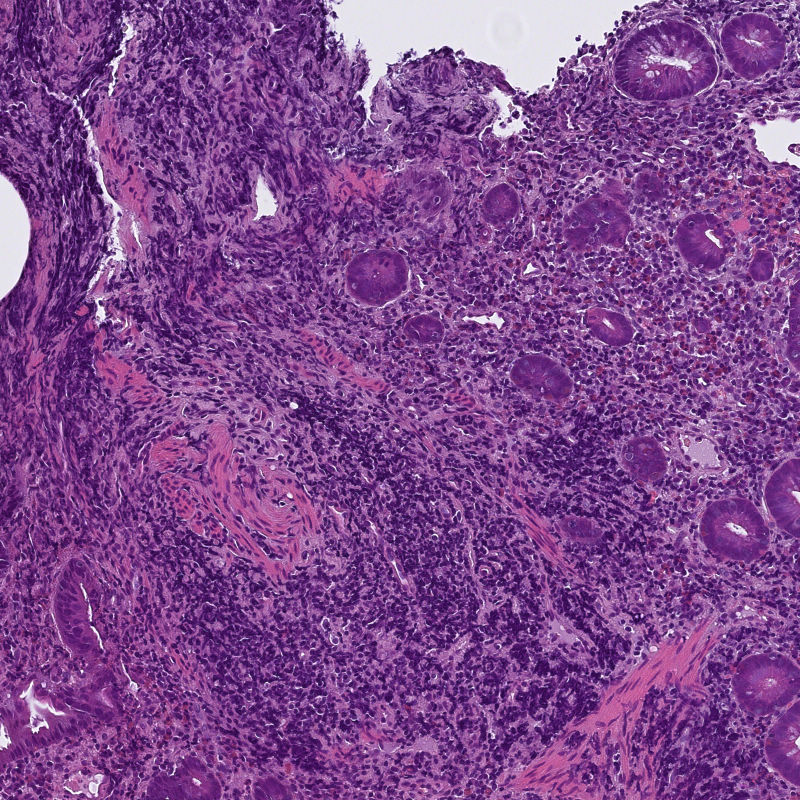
Colon biopsy, H&E, 10×.
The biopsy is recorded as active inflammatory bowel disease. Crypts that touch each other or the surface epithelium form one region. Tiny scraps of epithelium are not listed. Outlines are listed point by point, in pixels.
Epithelium makes up about 10% of the tissue, in 23 regions, 8 cut by the border.
Epithelium:
700,32 674,20 639,30 614,59 617,85 634,99 653,103 677,102 705,89 718,67 711,46
758,14 747,14 733,20 722,34 722,46 730,64 748,79 761,76 778,66 787,45 775,23
393,251 371,250 358,255 350,263 346,284 354,297 370,305 379,305 395,298 404,289 408,270 403,258
404,172 398,184 411,196 422,201 422,210 426,214 432,215 447,205 451,190 442,174 425,166
506,184 494,187 484,198 482,206 484,219 496,227 513,222 518,216 521,205 518,194
620,182 605,179 589,199 567,217 563,230 573,248 579,251 613,250 625,243 631,227 632,201
640,173 635,182 638,190 651,200 660,200 664,196 664,184 660,177 652,171 644,171
688,216 682,221 676,235 676,244 687,262 696,267 719,268 727,261 733,249 734,240 729,230 712,214 697,213
766,252 759,253 749,268 750,275 758,281 768,278 772,274 774,268 774,259
406,325 405,333 408,338 420,345 438,343 443,337 445,329 442,322 431,315 421,315 412,319
515,364 511,377 516,385 527,394 538,399 548,399 556,402 569,396 572,387 571,380 565,371 551,359 539,354 532,354 523,357
585,312 584,322 597,339 613,347 623,346 632,339 634,329 630,320 617,311 597,306
799,280 791,290 786,355 799,371
20,464 17,464 11,472 5,491 5,498 0,508 0,524 14,515 26,501 25,472
640,437 626,445 623,450 623,462 633,477 647,483 665,472 667,459 656,441 649,437
710,505 701,520 701,538 715,555 748,562 766,549 770,535 753,504 745,499 727,498
793,459 771,477 765,500 778,526 799,538 799,459
87,559 71,560 63,569 54,613 64,643 89,679 65,689 32,674 0,709 0,731 9,740 0,750 0,775 22,758 98,730 121,714 125,688 115,673 108,676 101,668 104,655 91,623 90,604 98,598 100,579
560,523 560,527 565,534 579,540 595,542 601,536 601,531 596,525 579,515 568,515
221,784 207,765 189,758 174,772 156,777 147,788 146,799 220,799
780,654 751,657 739,667 734,677 736,697 751,713 769,714 785,706 799,692 799,668
799,701 780,718 771,730 766,744 767,757 772,766 784,778 798,786 799,747 796,741 799,738
253,786 254,799 294,799 288,787 274,777 261,778